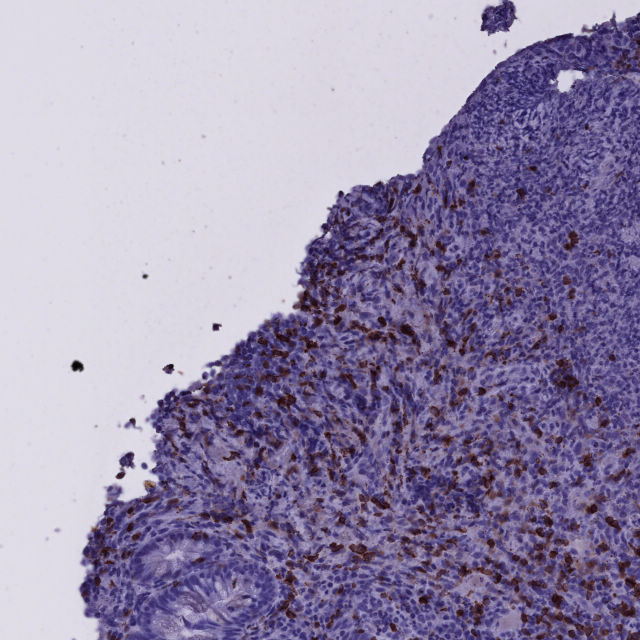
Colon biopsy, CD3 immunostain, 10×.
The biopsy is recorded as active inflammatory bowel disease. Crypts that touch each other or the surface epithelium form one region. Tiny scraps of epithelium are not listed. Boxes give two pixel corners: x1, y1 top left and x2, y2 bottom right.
Epithelium:
x1=126 y1=529 x2=276 y2=639
Epithelium makes up about 5% of the tissue, in 1 region, 1 cut by the border.